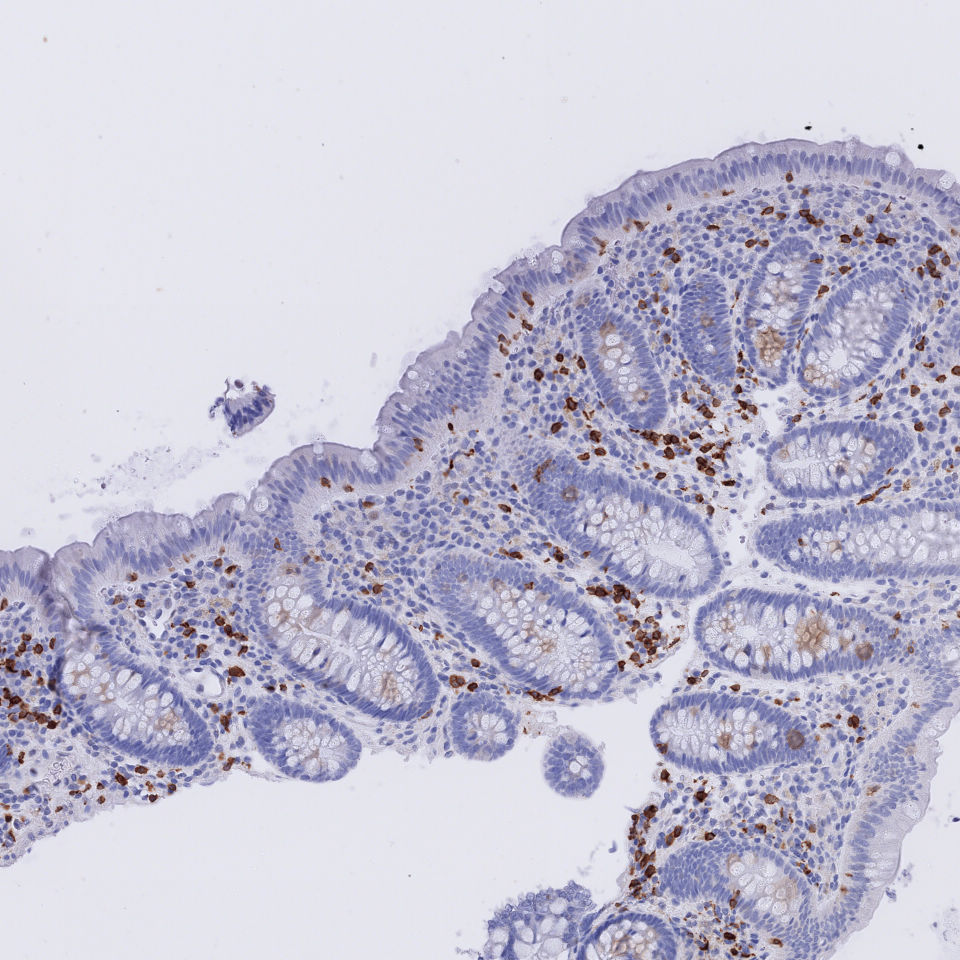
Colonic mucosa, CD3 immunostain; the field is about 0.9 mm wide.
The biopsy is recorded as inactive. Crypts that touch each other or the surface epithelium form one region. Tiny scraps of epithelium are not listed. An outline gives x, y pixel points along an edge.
Epithelium:
959,183 948,182 943,169 916,166 900,147 864,144 857,136 824,143 797,137 749,141 712,158 640,170 592,198 565,225 558,244 498,273 461,330 417,356 379,410 371,447 335,441 297,447 273,462 248,497 222,493 192,516 137,510 108,522 91,542 76,540 52,555 31,545 0,548 0,610 22,600 38,611 54,655 49,684 103,743 155,767 195,768 209,759 215,740 179,687 122,646 102,616 98,593 108,585 160,579 202,555 229,555 244,564 243,596 256,638 295,677 380,722 426,720 442,693 434,665 389,612 331,594 309,529 318,503 394,488 447,433 483,423 502,363 537,306 587,279 616,239 678,206 779,182 841,181 918,202 959,239
798,235 772,248 760,261 743,310 742,339 749,361 772,389 790,378 798,339 823,274 822,258
591,282 574,304 581,352 608,408 633,429 659,428 668,414 666,388 646,337
700,276 688,284 681,299 679,339 687,360 697,372 716,383 732,386 736,359 733,308 728,301 728,290 716,277
905,277 880,267 830,297 799,353 797,380 804,391 837,398 867,385 890,362 916,304
959,308 947,319 938,338 934,362 936,366 947,366 959,360
268,387 258,386 252,392 224,403 223,415 231,431 238,435 250,432 270,415 274,408 274,395
506,435 503,449 521,491 590,564 665,601 688,603 716,589 727,563 694,511 623,475 582,466 534,436
959,501 851,503 770,520 753,543 768,562 823,584 959,584
914,440 905,426 868,420 799,426 780,435 764,452 765,477 791,499 847,498 866,492 903,465 915,451
436,562 437,607 514,680 570,702 600,700 622,677 597,612 552,576 471,553
731,588 702,606 692,627 698,650 719,670 793,685 895,669 913,682 908,713 861,767 865,800 829,904 818,907 808,880 781,854 747,840 693,843 670,854 659,871 662,888 679,903 713,901 737,914 776,951 772,959 829,959 868,925 899,875 904,838 930,810 943,753 938,738 959,713 959,614 904,631 870,608 830,597
0,730 0,779 5,779 15,764 15,750
253,712 249,732 259,752 291,779 338,781 360,759 363,743 331,714 280,699 264,700
460,701 453,708 450,720 453,742 460,753 477,761 494,761 513,749 519,736 519,718 488,694
565,732 547,748 543,758 544,776 555,791 565,796 587,797 600,786 604,762 587,738 576,732
649,722 657,752 693,774 744,775 804,764 820,749 805,722 752,697 687,693 663,704
603,907 592,899 591,891 576,882 564,888 529,893 488,921 484,956 557,959 575,947
575,958 677,959 678,942 661,918 624,912 600,924 583,940
Epithelium makes up about 55% of the tissue, in 19 regions, 7 cut by the border.